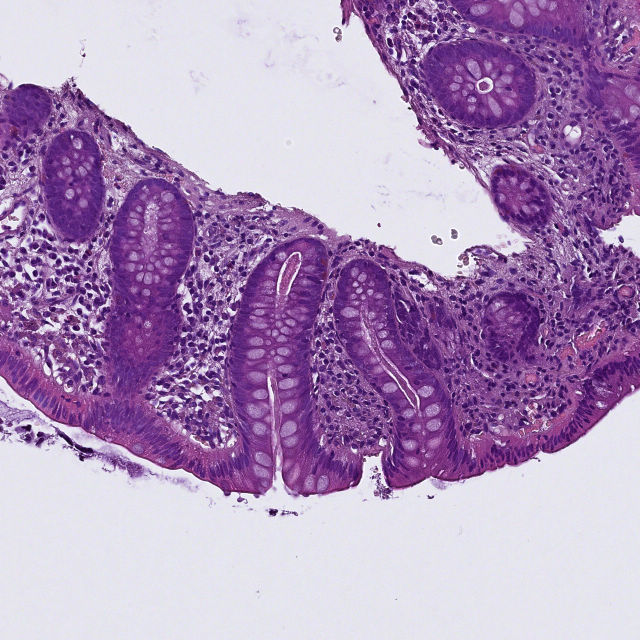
Colon biopsy, H&E, 10×.
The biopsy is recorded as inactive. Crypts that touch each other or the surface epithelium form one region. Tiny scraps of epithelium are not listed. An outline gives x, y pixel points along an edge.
Epithelium:
46,89 36,84 25,84 5,97 0,115 0,144 5,137 24,136 45,123 52,111 52,98
423,61 423,79 434,99 460,123 497,129 522,121 534,110 539,89 536,74 522,57 502,45 481,40 441,44
449,0 476,26 539,37 576,51 596,44 603,28 589,0
639,47 637,58 625,70 588,62 582,89 590,112 626,162 634,188 633,209 639,217
0,337 0,377 45,416 227,494 265,494 277,472 306,497 352,489 362,479 358,456 324,444 312,398 312,341 329,271 316,237 277,245 244,287 228,359 237,436 221,449 204,450 142,398 180,336 179,284 196,233 191,208 171,182 139,181 113,225 101,396 68,389 43,362
69,129 52,141 43,157 41,187 53,227 71,242 80,243 96,232 107,188 104,159 94,138 81,129
500,165 488,177 491,199 504,220 521,229 545,227 555,209 548,188 518,165
339,277 332,312 340,339 364,380 393,414 392,443 381,463 386,482 394,489 426,479 456,482 518,466 539,453 558,453 639,389 639,338 593,370 578,388 569,412 552,427 521,436 487,432 467,438 435,371 402,338 386,272 373,261 357,258
489,296 483,305 481,326 491,356 520,368 539,363 541,316 521,292 502,291
Epithelium makes up about 45% of the tissue, in 9 regions, 5 cut by the border.